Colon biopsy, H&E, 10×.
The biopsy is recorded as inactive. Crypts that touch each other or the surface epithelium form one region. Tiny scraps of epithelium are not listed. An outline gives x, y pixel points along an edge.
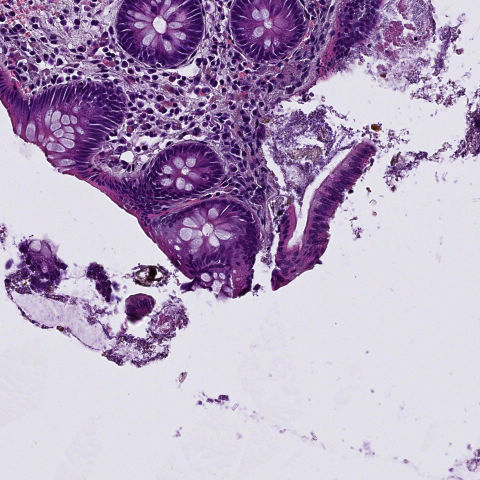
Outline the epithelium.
0,56 0,102 19,137 36,145 60,172 96,188 134,216 188,287 228,299 253,289 262,243 251,210 225,197 175,208 220,182 225,171 213,149 199,141 164,150 137,173 110,173 99,152 124,121 128,101 122,89 111,82 75,81 26,94 3,68
115,20 118,42 144,64 174,67 185,62 199,46 205,29 199,0 124,0
230,11 233,37 244,55 256,63 284,58 308,29 306,14 297,0 236,0
385,0 342,0 330,42 323,55 326,71 331,73 342,69 358,55 377,28
24,242 19,249 24,263 31,271 31,281 41,288 50,288 58,284 65,265 52,246 41,239
373,144 362,141 323,181 310,202 299,238 295,238 298,221 294,208 288,206 279,218 276,267 271,277 275,288 287,285 288,271 307,271 320,262 330,240 330,223 376,154
152,297 146,294 136,294 131,296 126,303 126,315 130,321 137,322 147,316 155,305
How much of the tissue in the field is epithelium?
About 35%.